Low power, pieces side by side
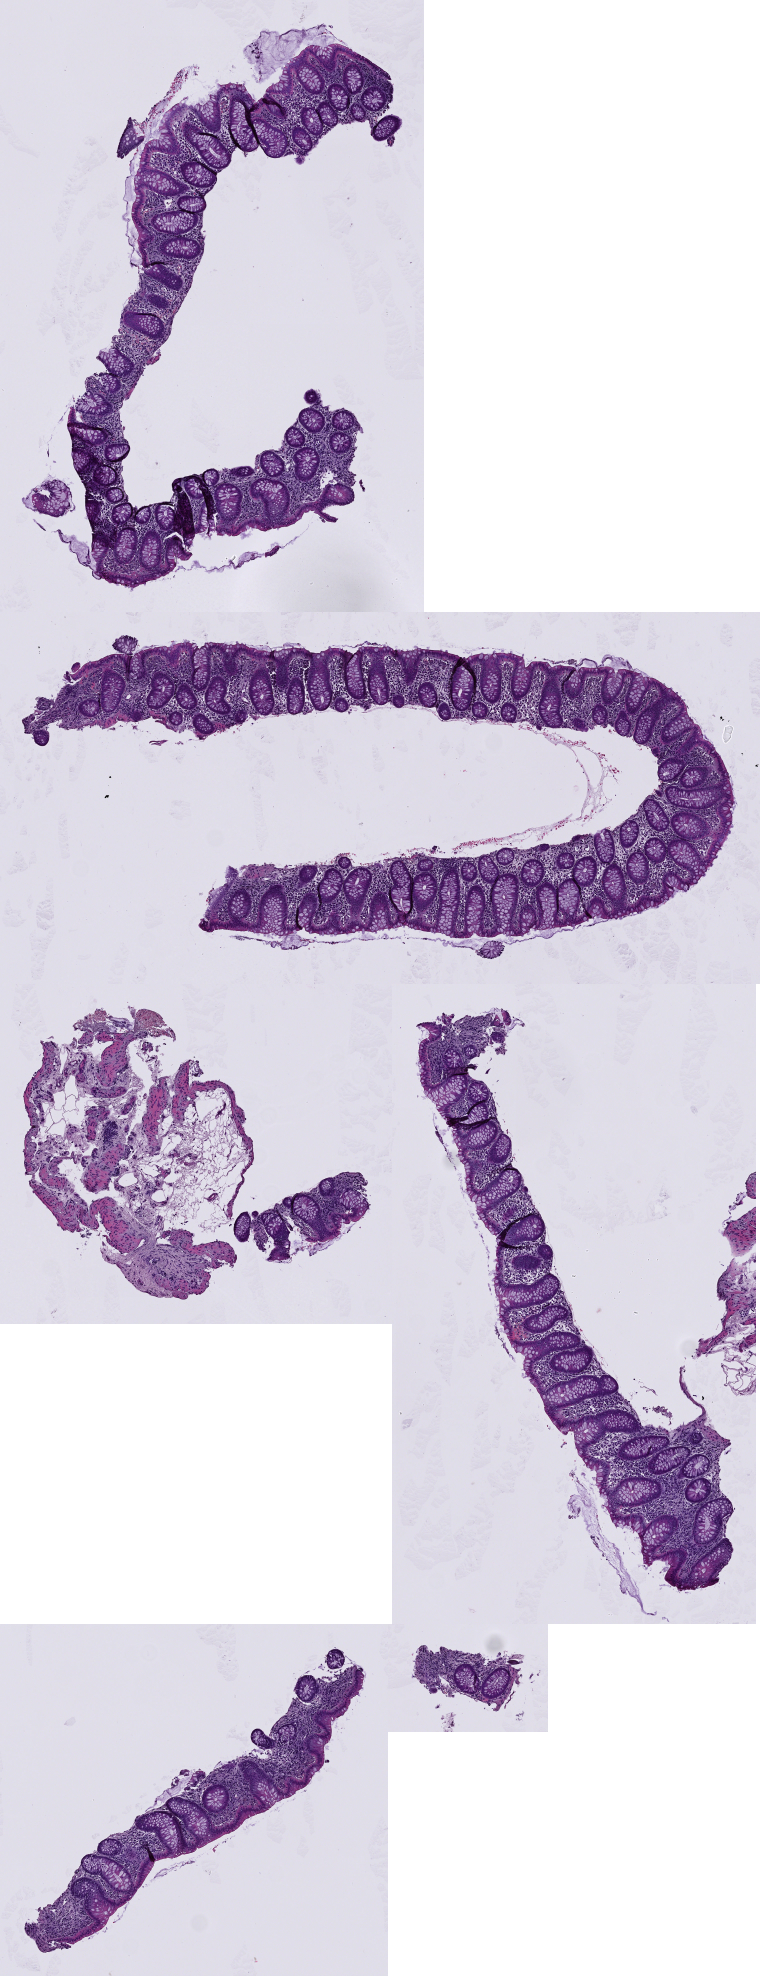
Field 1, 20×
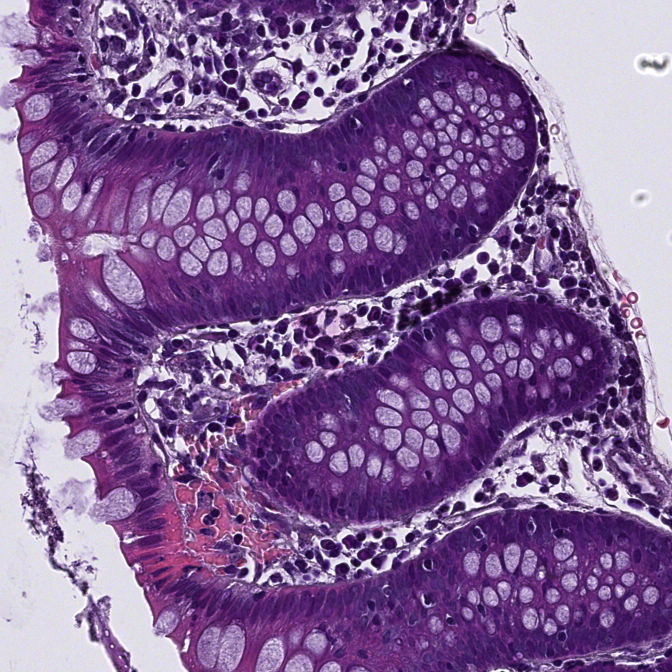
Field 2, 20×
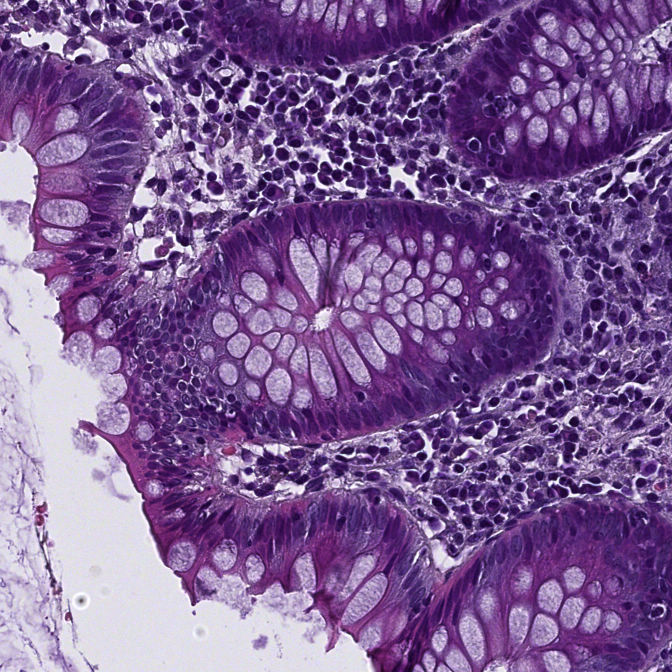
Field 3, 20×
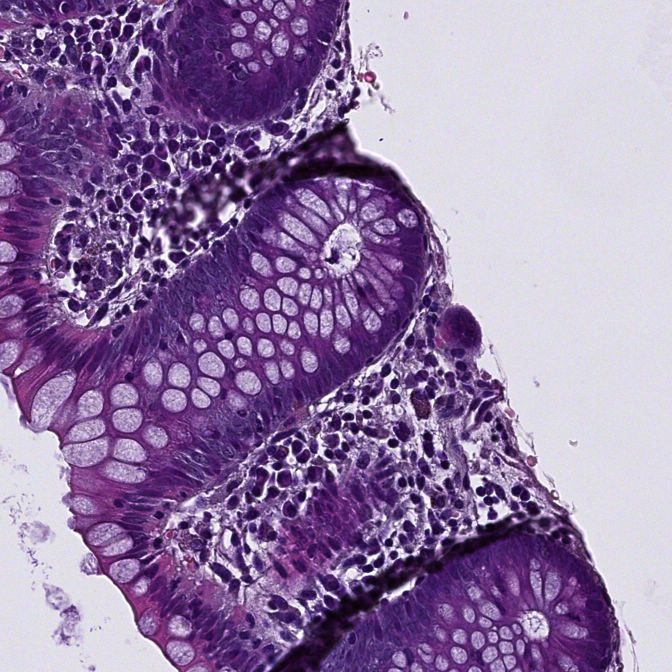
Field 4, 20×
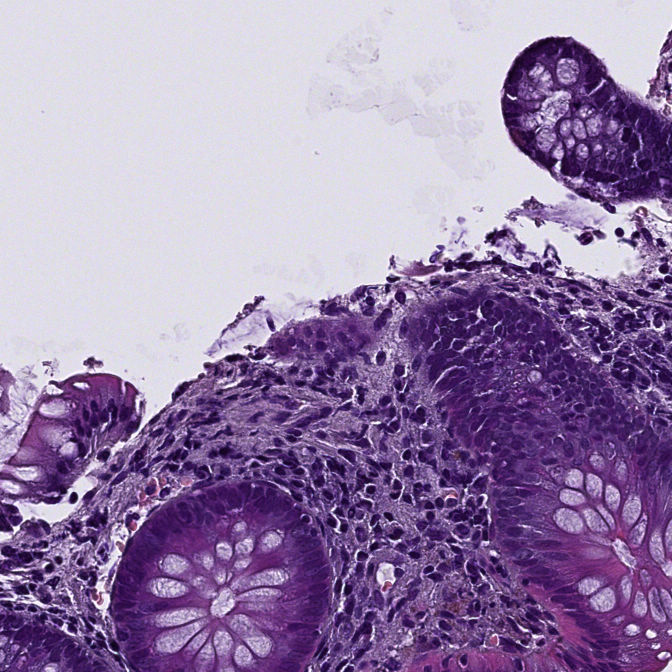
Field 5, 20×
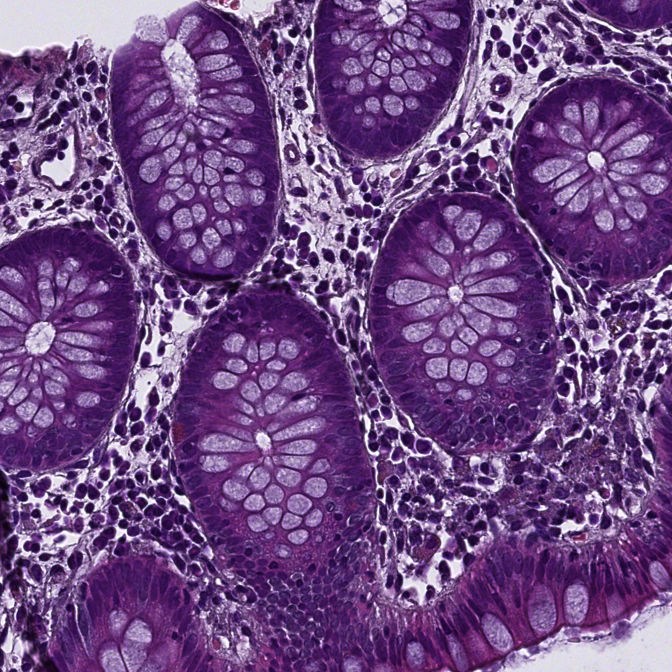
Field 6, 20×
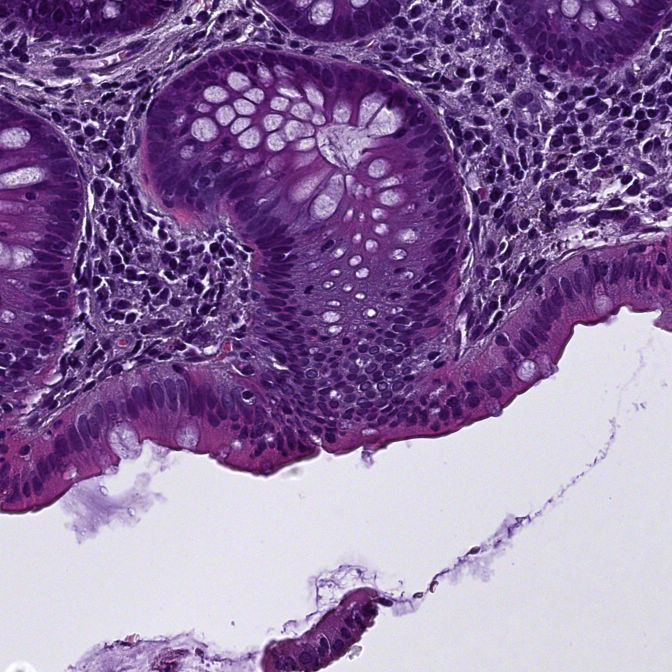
Endoscopic colon biopsy, H&E.
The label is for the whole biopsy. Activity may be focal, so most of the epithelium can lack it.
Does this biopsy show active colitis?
No active colitis: no neutrophils within the epithelium.